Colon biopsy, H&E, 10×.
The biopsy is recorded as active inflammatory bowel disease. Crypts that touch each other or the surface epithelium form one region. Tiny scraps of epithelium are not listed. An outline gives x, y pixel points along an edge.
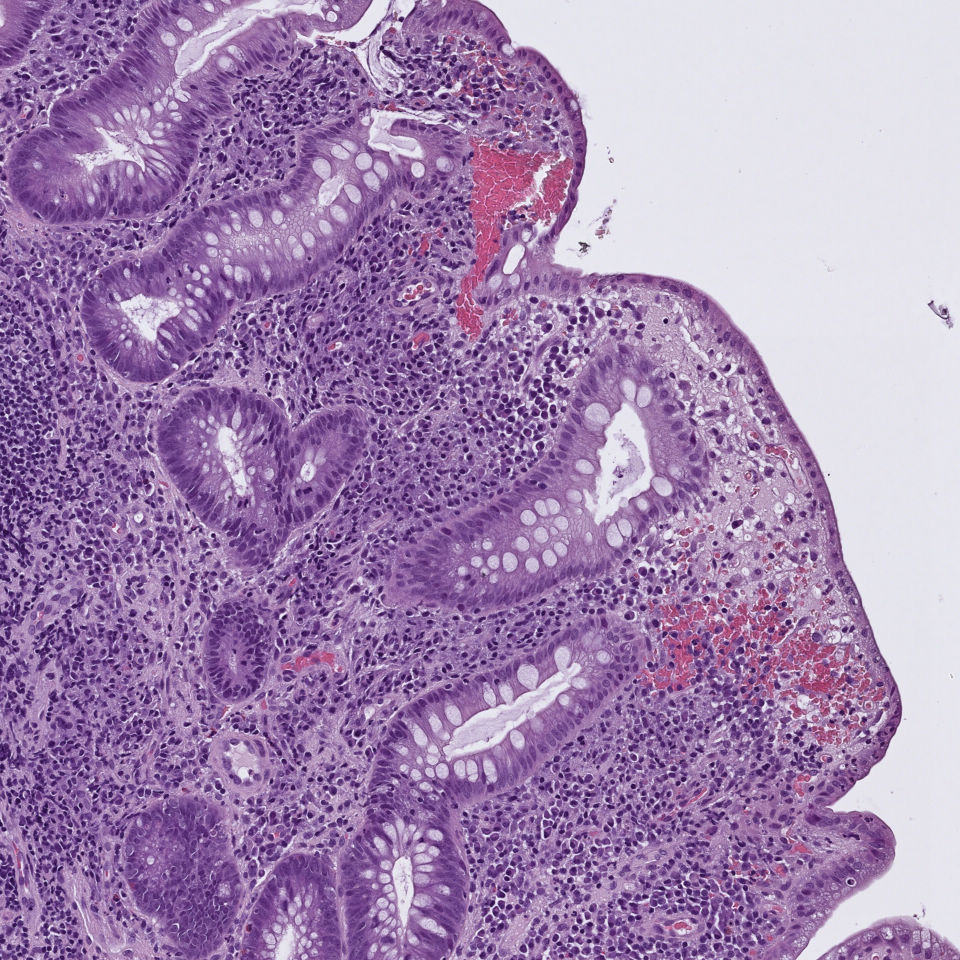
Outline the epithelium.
(64, 0) (0, 0) (0, 70) (22, 61) (35, 33)
(374, 0) (321, 0) (319, 12) (260, 16) (180, 79) (176, 61) (187, 41) (262, 0) (154, 0) (107, 70) (60, 99) (48, 124) (13, 148) (11, 195) (56, 226) (160, 211) (187, 183) (200, 139) (231, 114) (236, 85) (287, 63) (300, 38) (355, 26); excluding (85, 159) (103, 150) (106, 144) (106, 134) (124, 134) (129, 136) (140, 148) (142, 162) (115, 159) (108, 163) (95, 165) (90, 169)
(467, 140) (443, 123) (400, 118) (388, 134) (413, 140) (421, 155) (392, 155) (370, 144) (378, 105) (359, 102) (301, 138) (285, 180) (204, 207) (157, 248) (97, 276) (81, 306) (92, 347) (128, 381) (165, 379) (238, 305) (296, 289) (327, 267) (396, 192) (423, 200) (445, 191) (468, 160); excluding (122, 302) (142, 296) (158, 302) (172, 302) (178, 312) (165, 319) (156, 329) (154, 339) (150, 340) (122, 308)
(417, 0) (403, 23) (407, 32) (429, 45) (436, 41) (438, 35) (444, 34) (479, 37) (503, 63) (516, 67) (526, 75) (528, 87) (549, 89) (554, 94) (566, 117) (570, 131) (574, 171) (567, 191) (567, 198) (558, 216) (551, 225) (546, 225) (542, 231) (534, 222) (524, 222) (501, 234) (497, 250) (473, 292) (474, 301) (491, 312) (525, 296) (547, 296) (559, 301) (573, 301) (589, 293) (601, 293) (607, 288) (637, 288) (672, 294) (698, 317) (715, 342) (726, 352) (736, 357) (744, 367) (751, 384) (765, 401) (766, 407) (772, 414) (780, 434) (799, 454) (804, 475) (810, 482) (811, 494) (817, 498) (827, 539) (828, 569) (838, 585) (845, 609) (854, 621) (861, 648) (870, 659) (882, 681) (886, 701) (886, 719) (874, 736) (870, 747) (848, 755) (817, 786) (805, 810) (805, 820) (810, 826) (838, 840) (838, 856) (824, 867) (801, 875) (785, 887) (783, 897) (787, 914) (783, 924) (777, 930) (773, 946) (761, 958) (797, 959) (839, 905) (881, 877) (892, 864) (895, 857) (895, 839) (891, 829) (882, 819) (872, 812) (834, 810) (832, 806) (844, 797) (858, 781) (864, 779) (872, 768) (885, 757) (903, 715) (903, 704) (898, 685) (880, 651) (861, 595) (844, 559) (837, 515) (823, 472) (812, 449) (787, 411) (756, 348) (714, 300) (687, 283) (667, 277) (642, 273) (584, 274) (555, 261) (555, 246) (577, 205) (579, 186) (586, 165) (588, 137) (578, 96) (545, 56) (530, 47) (514, 46) (507, 29) (488, 7) (475, 0)
(662, 367) (631, 344) (607, 344) (574, 384) (541, 462) (401, 555) (390, 595) (462, 614) (509, 608) (607, 574) (652, 527) (699, 510) (711, 454); excluding (627, 404) (640, 417) (644, 427) (652, 476) (647, 489) (632, 497) (612, 515) (596, 522) (586, 495) (595, 493) (602, 471) (599, 451) (607, 441) (606, 431) (616, 414)
(361, 411) (325, 410) (297, 428) (262, 395) (230, 386) (191, 390) (160, 414) (158, 454) (171, 482) (223, 539) (230, 564) (252, 577) (352, 473) (368, 432)
(263, 597) (229, 598) (206, 627) (202, 648) (204, 680) (218, 702) (242, 704) (254, 697) (266, 681) (277, 635) (270, 622) (269, 605)
(640, 631) (616, 615) (588, 617) (535, 651) (405, 706) (378, 746) (365, 820) (338, 871) (315, 854) (285, 858) (251, 914) (240, 959) (276, 959) (290, 927) (285, 959) (342, 959) (336, 873) (348, 959) (446, 959) (468, 909) (455, 839) (461, 812) (525, 781) (642, 671) (650, 648); excluding (400, 858) (404, 858) (410, 861) (411, 882) (413, 888) (412, 899) (407, 913) (407, 920) (404, 924) (400, 917) (398, 906) (399, 900) (393, 877) (393, 869) (395, 863); excluding (579, 667) (569, 679) (566, 688) (552, 702) (512, 729) (497, 744) (462, 755) (451, 756) (447, 752) (455, 732) (479, 713) (511, 704) (523, 695) (538, 690) (558, 673) (574, 666)
(237, 737) (222, 745) (221, 763) (238, 784) (249, 788) (268, 778) (271, 769) (268, 752) (263, 744) (256, 740)
(176, 796) (133, 816) (123, 875) (139, 909) (170, 942) (173, 959) (204, 959) (230, 930) (242, 881) (224, 811) (202, 797)
(959, 952) (914, 920) (892, 918) (858, 932) (818, 959) (867, 959) (881, 951) (898, 959) (959, 959)
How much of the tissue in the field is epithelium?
About 35%.